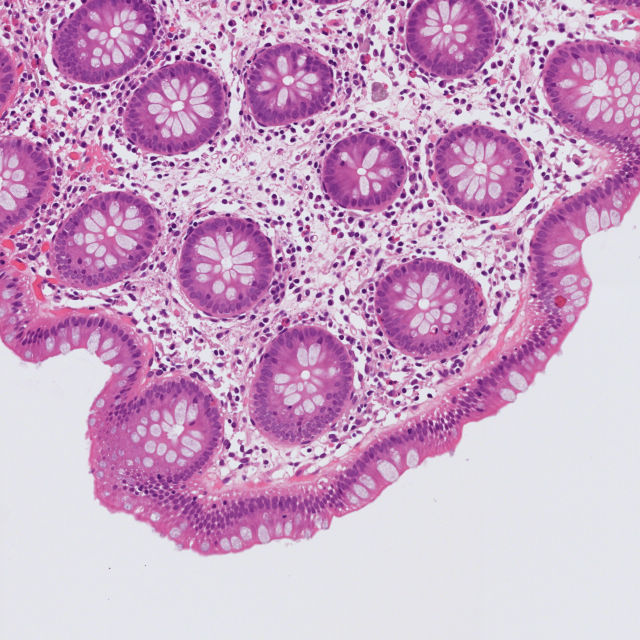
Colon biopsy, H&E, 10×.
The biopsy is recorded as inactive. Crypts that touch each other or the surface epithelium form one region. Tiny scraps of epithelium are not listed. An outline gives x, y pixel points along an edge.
Epithelium:
0,42 0,114 13,101 19,78 14,59
639,32 624,46 566,42 547,63 543,85 555,116 599,150 606,165 538,224 528,288 496,345 470,375 413,416 292,484 207,487 203,477 225,431 210,391 182,375 147,383 149,348 113,315 96,308 39,311 27,278 6,254 6,237 45,198 54,165 25,138 0,139 0,337 30,363 84,349 111,369 88,419 100,502 204,556 306,539 371,503 410,468 453,451 465,425 511,403 560,350 588,304 593,284 582,246 590,215 622,220 639,195
143,0 90,0 58,32 53,45 58,70 74,81 97,85 137,66 158,26 154,10
212,71 189,62 160,69 127,106 124,127 129,140 163,156 203,145 221,126 227,105 222,83
298,43 265,50 245,79 249,107 265,125 280,126 316,115 333,94 331,68
410,12 406,45 434,74 461,78 492,54 496,26 479,0 422,0
452,130 439,143 434,157 435,174 447,198 461,210 482,218 511,210 528,192 534,177 532,164 518,141 485,125 465,124
588,0 605,8 626,12 639,23 639,0
152,206 125,191 100,194 84,203 53,240 49,263 55,278 63,285 94,291 128,277 150,255 160,235
248,219 225,216 208,220 182,248 177,267 180,287 197,308 208,314 233,317 244,313 269,287 274,273 271,248 266,236
350,135 326,158 322,184 342,207 381,209 395,199 405,183 405,159 386,138 366,132
316,326 297,326 273,340 249,391 252,422 281,448 303,446 324,434 346,412 353,394 349,353
418,258 393,268 379,283 375,307 398,350 433,361 458,353 486,322 488,305 464,271
Epithelium makes up about 50% of the tissue, in 13 regions, 5 cut by the border.